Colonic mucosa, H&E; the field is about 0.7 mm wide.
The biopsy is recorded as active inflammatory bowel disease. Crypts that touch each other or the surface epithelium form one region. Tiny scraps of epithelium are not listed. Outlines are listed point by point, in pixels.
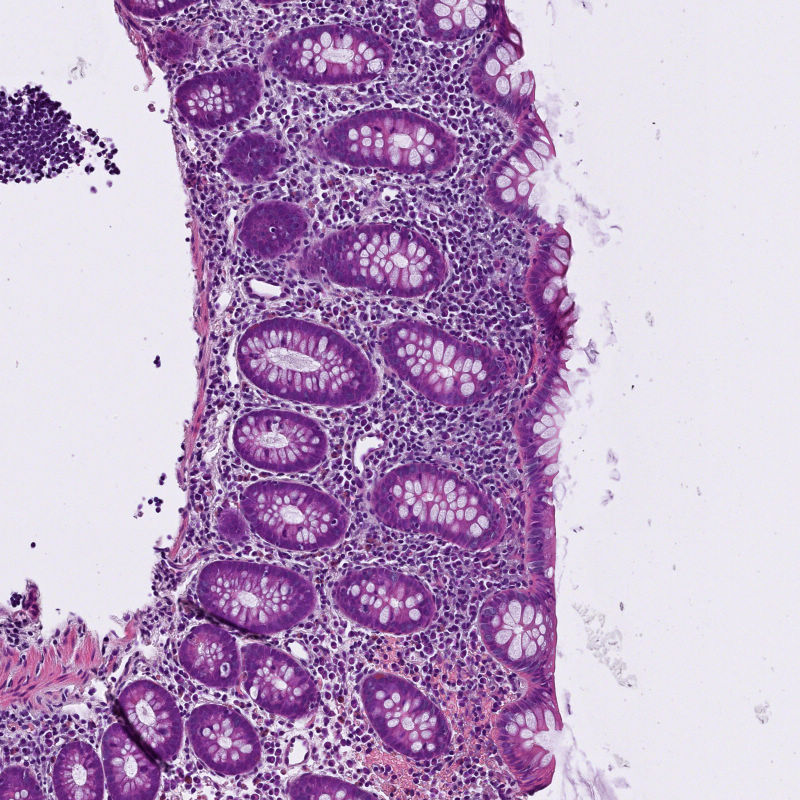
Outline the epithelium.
(119, 0) (131, 13) (148, 19) (176, 13) (199, 0)
(182, 32) (168, 32) (157, 42) (157, 53) (160, 57) (173, 62) (183, 58) (191, 50) (192, 41)
(259, 75) (244, 65) (198, 75) (176, 93) (176, 109) (196, 128) (211, 130) (248, 115) (260, 101)
(392, 52) (369, 30) (346, 24) (320, 25) (285, 35) (268, 49) (266, 59) (275, 71) (294, 82) (336, 86) (358, 84) (385, 74)
(457, 149) (453, 137) (442, 127) (398, 108) (375, 109) (338, 122) (314, 148) (318, 156) (354, 167) (384, 168) (401, 175) (442, 172) (453, 163)
(424, 0) (418, 14) (426, 33) (437, 41) (464, 41) (495, 29) (470, 80) (479, 96) (516, 125) (517, 141) (489, 174) (486, 198) (501, 213) (538, 232) (526, 290) (545, 342) (546, 366) (516, 425) (528, 483) (526, 559) (531, 585) (496, 594) (482, 607) (478, 622) (490, 653) (515, 670) (526, 684) (523, 696) (500, 714) (495, 738) (527, 797) (551, 784) (557, 764) (538, 737) (564, 725) (555, 683) (555, 491) (562, 446) (557, 418) (564, 416) (565, 400) (572, 393) (566, 363) (573, 347) (577, 306) (566, 275) (574, 250) (563, 226) (550, 223) (532, 202) (536, 163) (550, 161) (555, 144) (538, 113) (534, 74) (521, 72) (514, 81) (510, 72) (525, 52) (505, 0)
(248, 134) (238, 139) (226, 152) (224, 165) (237, 179) (255, 183) (266, 179) (279, 166) (284, 151) (266, 136)
(298, 207) (286, 202) (257, 205) (242, 221) (240, 236) (246, 247) (265, 259) (291, 248) (309, 224)
(297, 263) (306, 278) (328, 277) (342, 286) (399, 298) (430, 292) (442, 284) (448, 270) (433, 243) (393, 223) (357, 225) (334, 233)
(236, 348) (245, 376) (287, 401) (337, 408) (360, 403) (377, 389) (375, 371) (359, 349) (337, 332) (304, 319) (263, 321) (251, 327)
(383, 338) (381, 352) (387, 363) (412, 388) (445, 406) (465, 407) (484, 401) (504, 388) (510, 377) (507, 364) (490, 348) (459, 339) (421, 320) (396, 322)
(235, 424) (232, 442) (237, 453) (260, 469) (299, 473) (318, 465) (328, 449) (326, 434) (319, 424) (300, 413) (255, 410)
(241, 497) (241, 510) (254, 531) (293, 552) (333, 546) (343, 537) (348, 523) (345, 510) (335, 499) (300, 483) (260, 481)
(372, 494) (376, 514) (389, 526) (434, 534) (473, 550) (496, 543) (505, 528) (497, 504) (461, 475) (436, 464) (401, 466)
(180, 644) (182, 666) (205, 685) (223, 689) (235, 684) (243, 674) (247, 692) (260, 707) (273, 714) (296, 720) (315, 707) (319, 693) (314, 680) (292, 656) (280, 650) (252, 645) (242, 660) (230, 634) (212, 624) (196, 626)
(197, 580) (197, 595) (207, 612) (249, 636) (288, 630) (313, 610) (317, 600) (307, 580) (275, 564) (215, 561)
(334, 589) (343, 614) (376, 631) (399, 635) (416, 631) (429, 623) (435, 611) (434, 598) (419, 580) (390, 568) (354, 571)
(0, 776) (0, 799) (46, 799) (39, 783) (27, 769) (13, 766)
(173, 696) (153, 681) (129, 683) (116, 704) (116, 721) (103, 735) (101, 757) (82, 741) (61, 748) (52, 772) (57, 798) (104, 799) (107, 789) (113, 799) (155, 799) (162, 769) (184, 735)
(198, 708) (188, 722) (188, 736) (198, 757) (216, 772) (230, 776) (254, 768) (261, 759) (262, 747) (251, 723) (227, 706) (207, 704)
(363, 682) (365, 712) (387, 745) (418, 761) (447, 752) (452, 740) (449, 723) (416, 686) (390, 673) (374, 674)
(289, 790) (291, 799) (378, 799) (352, 783) (319, 774) (300, 776)
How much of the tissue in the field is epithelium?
About 40%.